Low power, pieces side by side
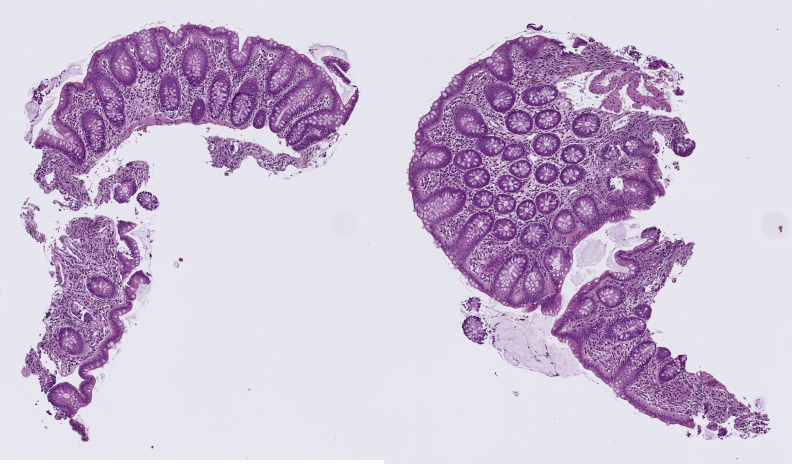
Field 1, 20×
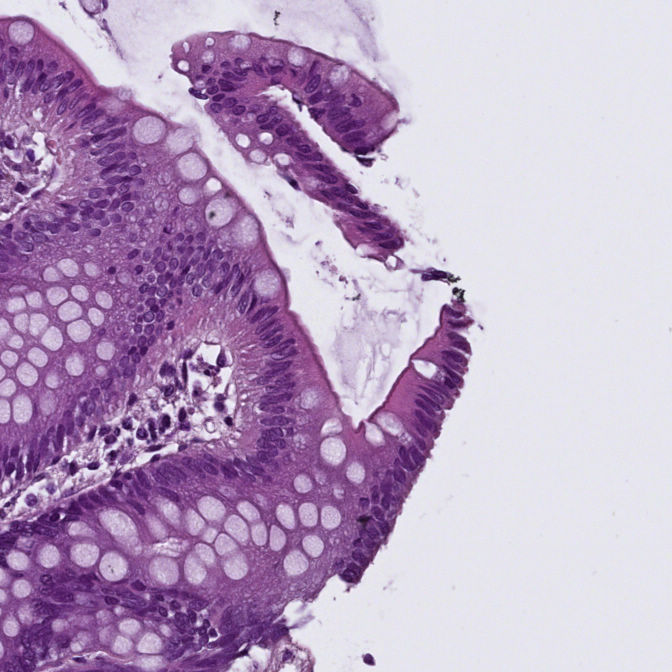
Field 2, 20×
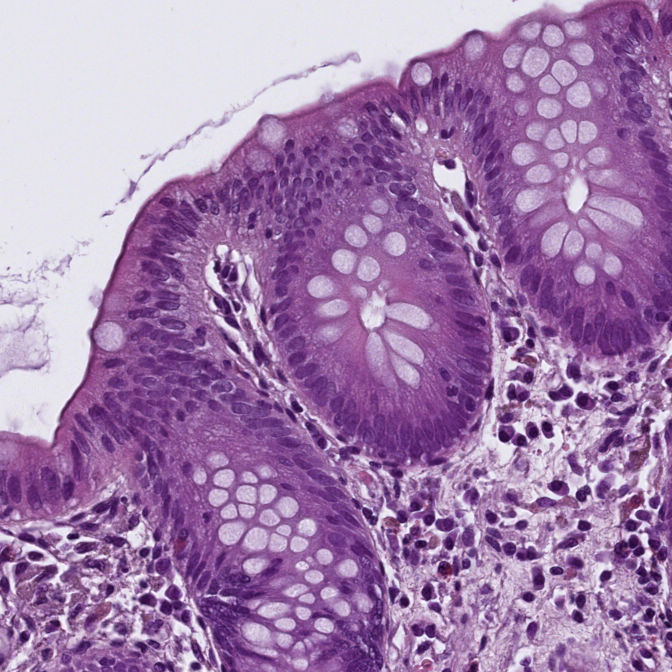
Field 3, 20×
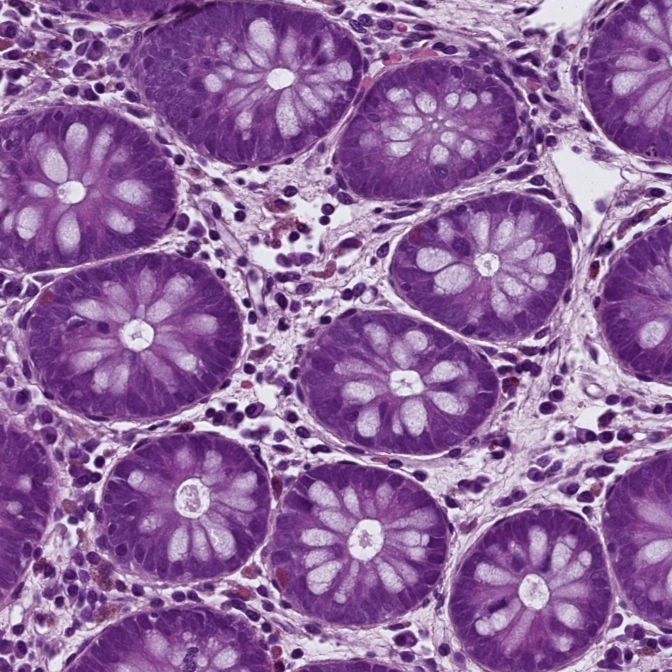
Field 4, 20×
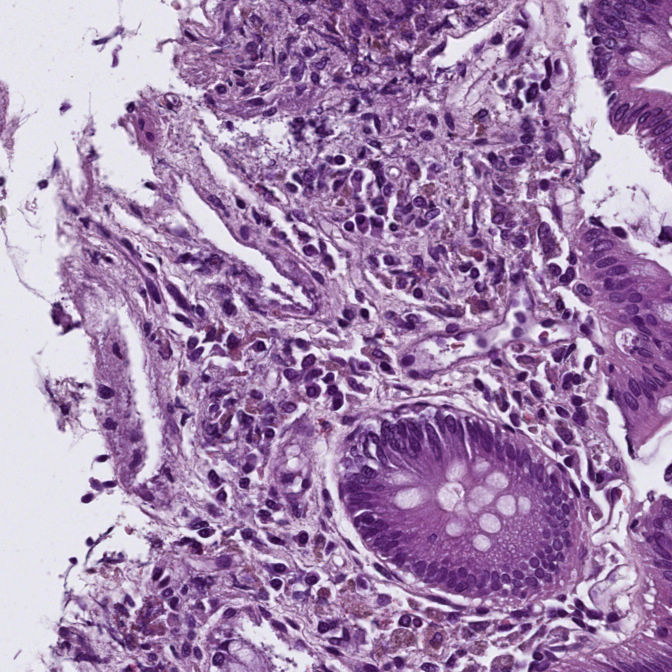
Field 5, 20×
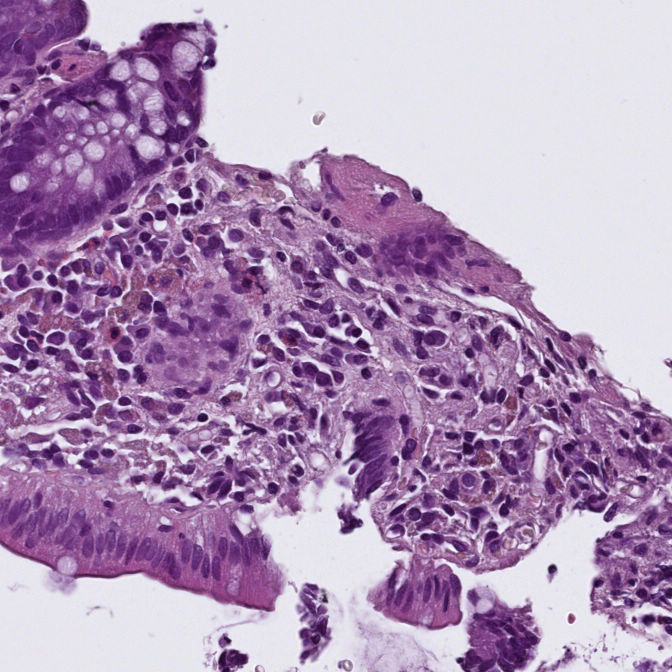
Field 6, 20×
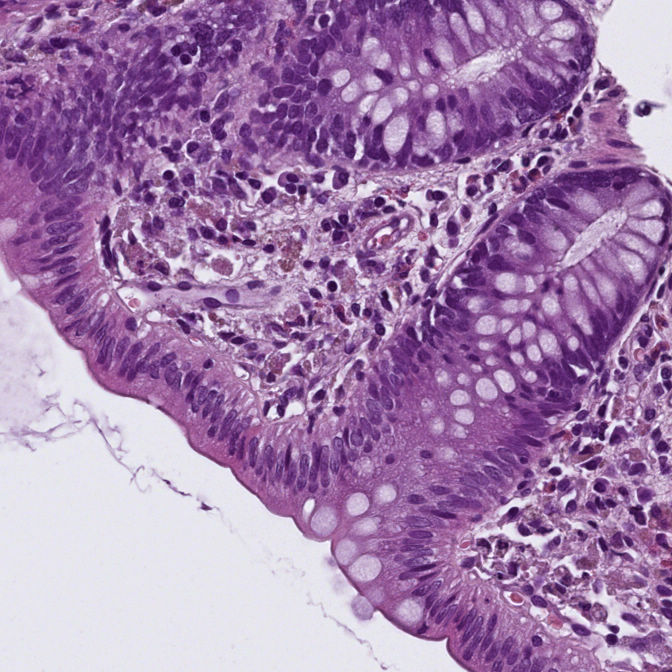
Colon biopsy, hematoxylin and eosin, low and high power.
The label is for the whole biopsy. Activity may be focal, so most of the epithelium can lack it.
Colonic mucosa without active inflammation.